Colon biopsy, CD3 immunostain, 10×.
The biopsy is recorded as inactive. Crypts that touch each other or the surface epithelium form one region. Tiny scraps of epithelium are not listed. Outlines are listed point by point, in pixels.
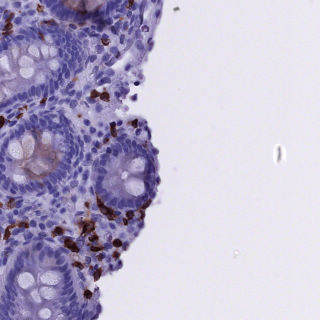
Epithelium:
68,121 48,115 30,117 7,135 0,145 3,190 30,195 59,189 78,151
83,42 51,23 29,24 0,41 0,111 46,95 77,75 87,57
43,0 46,6 55,16 61,19 72,20 75,22 97,21 110,15 123,1
16,255 0,287 0,319 98,319 97,301 79,284 60,249 39,242
146,142 128,137 120,139 97,159 93,168 95,195 106,209 143,209 153,199 157,185 157,164
Epithelium makes up about 45% of the tissue, in 5 regions, 4 cut by the border.